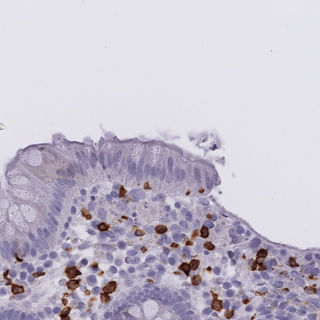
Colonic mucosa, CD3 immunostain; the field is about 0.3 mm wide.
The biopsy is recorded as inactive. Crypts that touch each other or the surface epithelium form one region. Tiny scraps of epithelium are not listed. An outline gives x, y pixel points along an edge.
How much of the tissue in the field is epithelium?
About 35%.
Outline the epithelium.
219,171 208,158 159,138 107,133 30,144 6,164 0,181 0,259 35,260 51,250 74,197 94,183 199,196 221,185
0,306 0,319 46,319 30,309 17,306
101,318 201,319 192,297 187,291 154,282 137,286 127,292